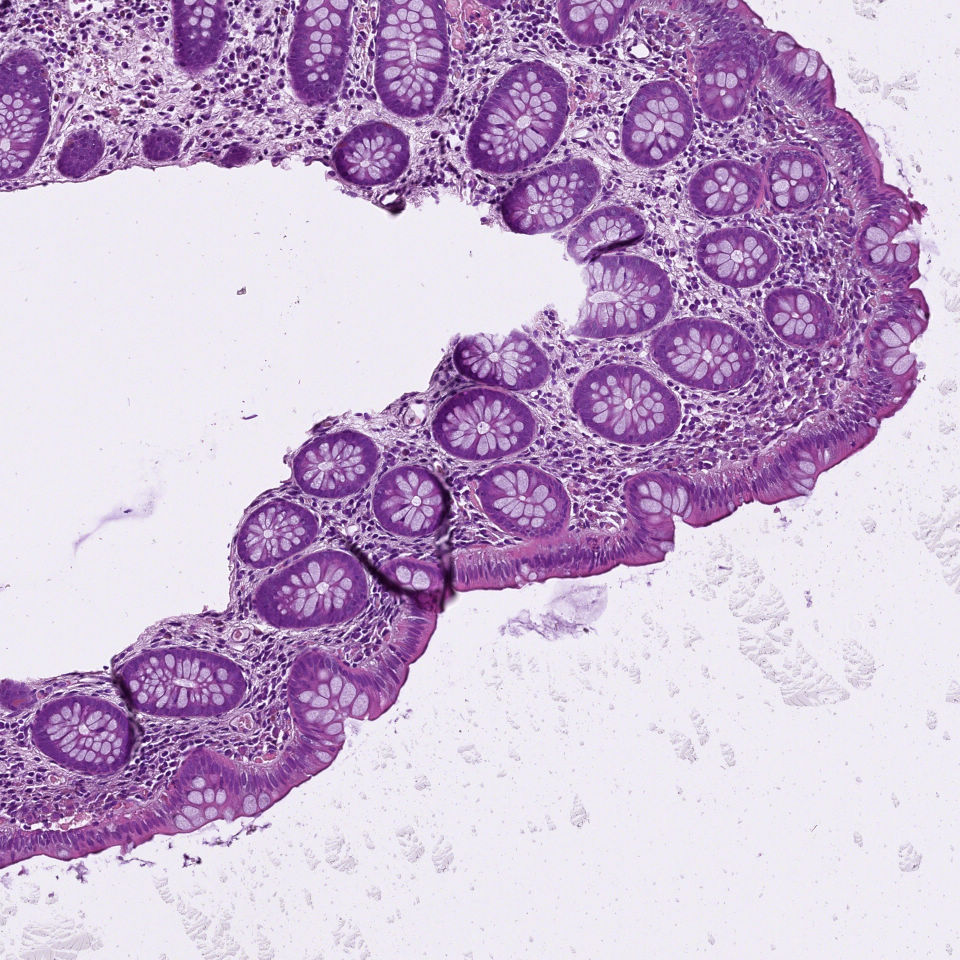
Colon biopsy, H&E, 10×.
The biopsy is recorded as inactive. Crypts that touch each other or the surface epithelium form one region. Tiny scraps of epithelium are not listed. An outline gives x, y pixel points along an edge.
Epithelium:
(29, 49) (15, 51) (0, 64) (0, 181) (17, 179) (30, 169) (52, 119) (49, 75)
(821, 55) (786, 32) (767, 27) (744, 0) (558, 3) (566, 35) (585, 46) (613, 39) (639, 6) (682, 15) (693, 29) (698, 99) (708, 117) (720, 122) (739, 115) (755, 95) (756, 85) (764, 83) (809, 124) (858, 205) (856, 250) (879, 282) (886, 306) (865, 335) (863, 358) (836, 411) (745, 464) (708, 474) (636, 475) (626, 487) (627, 521) (607, 533) (570, 534) (568, 494) (557, 479) (520, 463) (492, 469) (478, 489) (483, 509) (500, 529) (526, 544) (503, 550) (465, 545) (432, 563) (400, 558) (386, 565) (378, 577) (380, 589) (403, 607) (391, 641) (364, 668) (349, 668) (324, 652) (307, 652) (295, 661) (287, 688) (297, 732) (275, 762) (246, 766) (197, 750) (162, 795) (128, 815) (62, 830) (0, 828) (0, 870) (42, 855) (69, 862) (115, 846) (126, 854) (156, 835) (188, 834) (217, 820) (257, 818) (334, 762) (346, 740) (348, 718) (374, 721) (396, 703) (410, 666) (425, 653) (439, 616) (459, 593) (519, 589) (549, 579) (598, 576) (620, 565) (659, 563) (674, 546) (675, 516) (702, 528) (744, 504) (772, 505) (806, 496) (822, 473) (871, 443) (882, 421) (903, 408) (918, 383) (919, 367) (909, 348) (926, 331) (931, 314) (923, 292) (912, 285) (920, 278) (920, 242) (903, 236) (913, 231) (914, 221) (922, 220) (925, 207) (885, 181) (877, 149) (862, 125) (836, 105) (833, 73)
(171, 0) (175, 66) (185, 73) (199, 74) (217, 61) (225, 45) (229, 14) (226, 0)
(356, 0) (298, 0) (287, 63) (291, 86) (306, 103) (325, 103) (341, 86)
(387, 122) (361, 124) (340, 142) (333, 163) (343, 180) (364, 189) (391, 184) (404, 173) (411, 157) (409, 140)
(379, 0) (376, 90) (384, 105) (400, 117) (415, 119) (432, 113) (446, 92) (450, 73) (445, 0)
(557, 69) (528, 61) (497, 82) (470, 129) (466, 152) (473, 166) (495, 175) (510, 174) (551, 151) (570, 111) (569, 90)
(674, 81) (644, 85) (624, 117) (622, 149) (637, 166) (649, 169) (662, 166) (676, 158) (690, 142) (695, 128) (691, 101)
(95, 131) (79, 130) (72, 133) (65, 141) (57, 160) (57, 168) (64, 176) (83, 177) (99, 163) (105, 146)
(153, 130) (143, 141) (145, 156) (157, 163) (171, 160) (179, 153) (182, 143) (181, 137) (172, 130)
(252, 149) (244, 144) (232, 145) (222, 156) (221, 163) (230, 169) (248, 164) (254, 156)
(596, 167) (581, 158) (570, 158) (523, 178) (503, 198) (500, 211) (504, 222) (524, 235) (553, 233) (571, 225) (600, 187)
(622, 205) (592, 212) (567, 240) (567, 251) (584, 266) (590, 289) (617, 296) (595, 304) (589, 301) (578, 317) (576, 335) (597, 340) (632, 337) (659, 324) (672, 306) (674, 293) (666, 273) (650, 260) (626, 253) (643, 241) (647, 228) (636, 211)
(827, 173) (819, 158) (808, 150) (782, 146) (774, 151) (763, 172) (739, 160) (711, 163) (691, 180) (689, 198) (701, 213) (711, 218) (741, 215) (762, 199) (778, 211) (790, 213) (807, 209) (822, 198)
(704, 236) (696, 250) (698, 264) (714, 281) (735, 289) (763, 281) (779, 257) (776, 244) (750, 227) (730, 227)
(527, 335) (512, 332) (500, 343) (492, 336) (475, 335) (458, 344) (453, 356) (456, 367) (482, 387) (458, 393) (437, 412) (433, 435) (445, 451) (463, 460) (486, 462) (513, 455) (531, 443) (536, 419) (509, 393) (540, 387) (549, 377) (550, 365)
(576, 387) (573, 407) (584, 425) (623, 445) (643, 446) (669, 437) (682, 415) (678, 399) (661, 381) (629, 364) (593, 370)
(654, 337) (651, 351) (662, 370) (696, 390) (723, 393) (738, 388) (751, 377) (757, 361) (751, 344) (716, 319) (684, 318)
(774, 291) (764, 303) (764, 315) (773, 330) (795, 347) (821, 346) (829, 338) (835, 322) (826, 301) (801, 287)
(309, 510) (285, 499) (276, 499) (257, 508) (246, 518) (236, 537) (240, 558) (246, 565) (260, 570) (275, 566) (309, 547) (319, 529)
(372, 440) (351, 429) (317, 437) (293, 460) (292, 475) (304, 492) (317, 498) (335, 500) (352, 495) (377, 469) (379, 453)
(378, 483) (372, 507) (381, 525) (389, 532) (420, 539) (438, 535) (446, 528) (453, 502) (443, 483) (428, 468) (404, 465)
(364, 572) (349, 555) (322, 550) (265, 580) (255, 593) (254, 606) (278, 628) (338, 625) (364, 607) (369, 592)
(0, 682) (0, 704) (4, 707) (19, 711) (32, 703) (34, 698) (28, 686) (21, 681) (7, 678)
(36, 716) (32, 726) (36, 745) (67, 768) (108, 776) (132, 758) (137, 741) (134, 726) (124, 712) (104, 699) (66, 696) (49, 703)
(118, 677) (128, 706) (167, 719) (219, 717) (234, 709) (247, 691) (234, 662) (192, 647) (147, 650) (130, 660)
Epithelium makes up about 50% of the tissue, in 26 regions, 6 cut by the border.